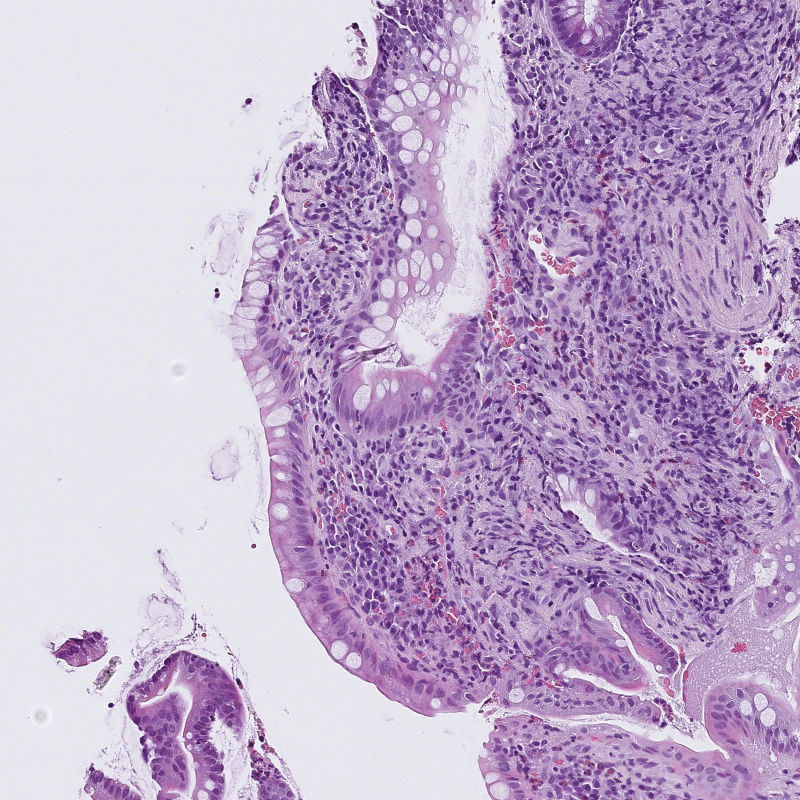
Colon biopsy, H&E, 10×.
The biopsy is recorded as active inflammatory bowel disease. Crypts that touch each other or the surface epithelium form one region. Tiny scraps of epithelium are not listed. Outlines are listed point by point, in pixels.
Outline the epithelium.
377,0 376,63 370,76 347,81 367,103 383,145 397,216 371,255 366,294 337,338 331,403 342,427 362,437 418,423 466,429 482,408 479,317 458,321 426,371 394,330 406,302 434,291 451,270 439,149 449,109 472,88 460,76 479,62 466,31 480,14 476,0
546,15 562,47 580,58 594,60 616,48 628,21 631,0 597,0 589,22 585,20 586,0 546,0
270,218 257,231 252,250 258,257 244,274 236,304 240,309 257,311 251,320 255,343 242,363 251,380 266,370 262,381 273,384 259,397 271,401 260,409 269,456 269,535 283,582 330,657 346,671 372,683 388,699 428,717 461,712 468,704 494,693 507,709 521,708 544,717 565,720 600,714 658,725 662,714 650,701 634,694 611,693 565,674 573,669 635,692 649,686 637,656 657,673 673,675 680,662 675,650 614,587 584,589 573,605 578,617 576,629 568,637 535,650 539,666 553,684 518,667 503,671 500,677 490,674 485,680 441,683 408,672 364,632 351,607 334,590 316,547 308,407 293,352 275,330 277,280 292,234 283,216
553,467 551,478 542,485 556,502 578,502 594,516 598,529 621,549 634,553 644,548 646,542 642,532 630,519 619,496 602,478 562,465
781,434 774,441 774,446 782,464 796,484 792,511 793,525 785,533 786,541 783,544 776,542 769,550 776,562 776,574 770,584 760,586 755,594 761,624 766,621 775,622 799,603 799,464 790,454 785,438
107,640 99,632 86,632 67,641 57,652 57,657 74,668 86,666 106,654
799,638 794,707 750,680 725,681 709,693 704,723 716,750 699,752 671,740 655,741 610,723 573,723 567,729 659,757 676,770 697,799 754,799 760,774 744,743 799,758
179,651 129,692 127,711 142,733 141,756 158,785 156,799 180,799 188,791 191,780 185,748 194,764 192,799 223,799 223,754 210,732 218,719 239,734 246,721 245,709 235,685 219,665 194,653
527,714 496,718 488,740 484,743 486,754 478,759 492,799 535,799 528,792 520,769 514,763 519,753 510,748 510,736 531,720
85,786 93,799 141,799 128,785 98,770 89,775
258,779 258,799 296,799 290,787 277,777 264,775
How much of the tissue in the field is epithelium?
About 30%.